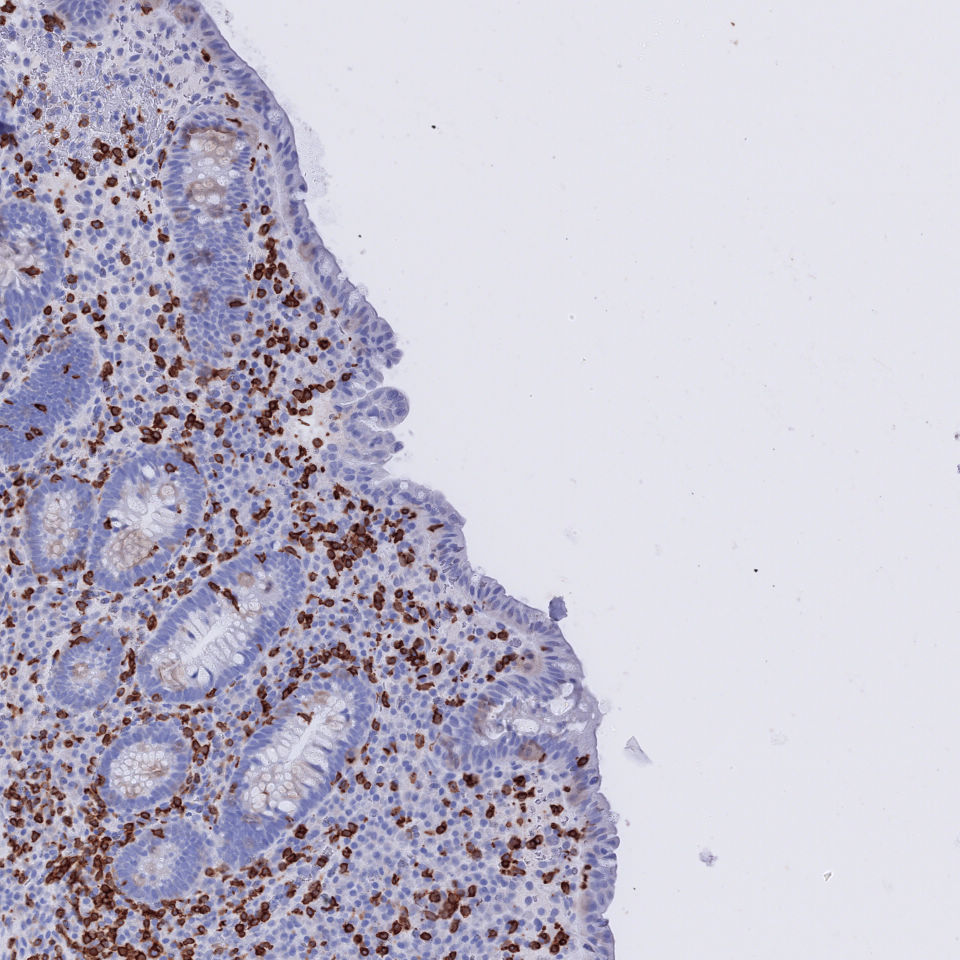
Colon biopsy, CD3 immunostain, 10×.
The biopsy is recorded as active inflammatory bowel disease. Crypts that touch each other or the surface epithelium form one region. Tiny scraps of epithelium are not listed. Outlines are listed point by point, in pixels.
Epithelium makes up about 35% of the tissue, in 10 regions, 4 cut by the border.
Epithelium:
0,74 0,158 14,133 11,122 12,92 8,82
38,0 70,29 84,33 101,30 120,6 133,0 163,9 204,48 235,96 228,107 210,106 193,114 163,159 162,194 173,221 180,308 190,357 201,367 221,364 245,337 250,321 244,285 252,171 260,139 270,148 281,211 296,252 329,312 353,338 349,367 329,386 337,400 356,401 342,423 342,436 321,456 328,477 366,499 414,510 449,584 536,648 532,662 491,682 448,720 435,738 433,756 450,771 522,762 547,766 560,776 564,800 581,827 578,930 583,959 616,959 616,939 604,914 615,896 619,819 601,791 600,702 584,683 584,664 559,625 568,616 566,602 555,596 545,611 508,594 497,579 472,565 463,531 467,521 445,494 408,477 393,477 385,467 404,449 393,429 408,416 410,400 400,389 384,384 383,370 392,370 404,352 390,323 350,280 311,218 311,186 288,111 231,46 201,0
30,201 0,207 0,372 14,334 52,300 63,265 55,220
89,331 71,330 3,401 0,456 7,463 30,459 91,400 98,358
192,455 166,446 125,462 106,482 98,507 81,478 47,477 23,511 34,570 59,579 87,564 90,581 109,591 162,573 204,511 206,480
111,628 96,625 64,646 49,680 56,701 85,712 103,705 114,692 124,644
287,543 264,541 224,564 165,618 137,661 137,679 149,696 195,703 249,671 307,590 300,558
184,739 166,724 141,727 118,739 97,771 100,797 119,810 137,811 177,793 191,763
353,669 323,671 289,689 243,751 223,799 218,852 225,870 243,868 267,850 355,760 373,703 372,691
208,836 186,821 150,830 118,856 117,888 150,903 186,896 210,859